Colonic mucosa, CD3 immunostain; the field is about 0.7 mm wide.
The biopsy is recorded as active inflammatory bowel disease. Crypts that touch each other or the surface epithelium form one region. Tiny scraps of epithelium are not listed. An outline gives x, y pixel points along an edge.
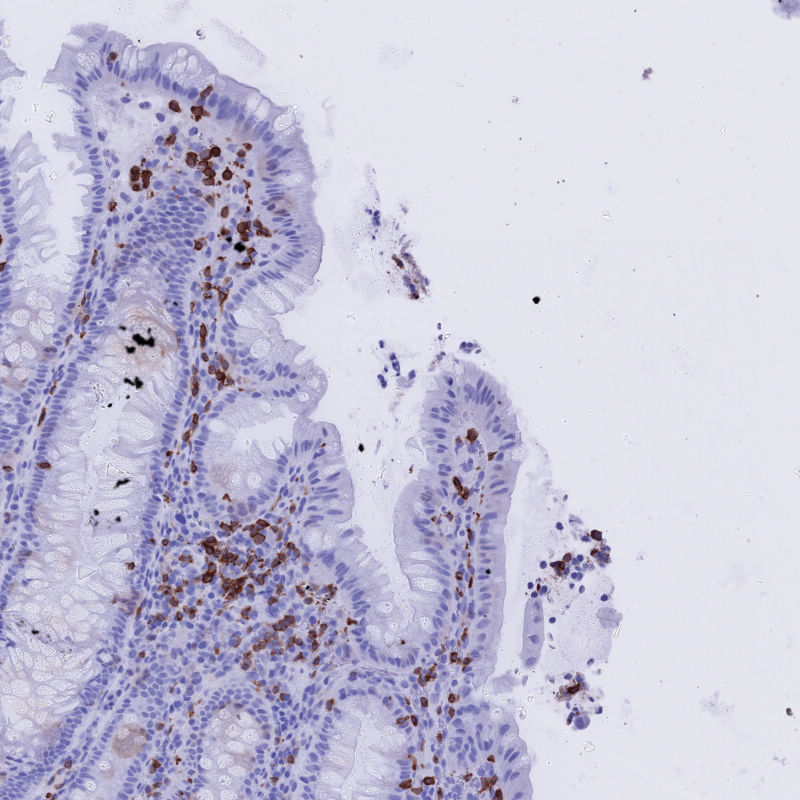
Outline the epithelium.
75,27 76,42 62,45 43,78 72,100 74,134 57,132 54,147 75,154 81,165 67,165 74,176 90,176 80,198 83,213 73,219 78,252 68,256 69,280 33,272 51,259 43,252 57,237 44,223 51,192 39,165 47,156 31,132 12,147 0,144 0,487 73,327 112,209 95,100 114,89 176,100 253,154 257,212 281,245 240,281 221,311 223,356 232,371 259,387 223,392 200,424 189,466 196,502 218,529 236,531 274,500 290,470 299,467 306,484 296,538 302,559 338,594 356,656 406,672 440,646 451,626 454,567 437,515 456,489 452,438 461,425 474,424 487,450 474,547 476,609 449,711 446,759 451,769 469,772 492,755 504,799 533,799 534,759 520,735 517,702 493,699 519,684 511,671 495,673 506,622 506,529 525,447 507,390 475,363 455,358 425,392 417,430 424,462 392,514 394,557 406,586 397,592 353,520 356,483 342,434 334,423 312,416 328,377 313,358 296,360 306,347 286,338 278,319 315,284 325,245 314,206 318,173 301,122 286,124 288,107 221,72 185,42 140,46 99,23; excluding 293,415 291,437 279,440 282,444 281,449 277,448 275,441 272,443 271,446 275,455 272,458 261,449 259,443 255,440 247,449 237,449 235,447 236,436 241,429 254,427 257,423 264,420 284,418 286,410
0,20 0,135 3,135 7,129 3,122 10,121 15,98 10,95 6,98 2,97 1,84 7,79 11,80 13,77 23,77 26,73 8,56 4,48 4,22
185,168 121,239 36,438 0,582 0,799 30,799 115,680 145,596 215,210 211,186; excluding 126,386 133,392 126,396 126,402 122,407 117,423 117,437 109,447 110,452 120,465 115,472 108,472 100,481 99,486 93,489 89,485 91,459 82,445 83,435 95,427 98,422 97,414 101,409 114,407 115,398 120,393 121,388
538,596 533,597 526,603 521,625 519,659 523,670 530,672 535,670 540,661 546,639 545,605
164,662 137,678 56,799 135,798 166,719 172,681
246,682 224,682 197,705 176,783 165,799 255,799 269,764 272,724
395,694 353,682 326,701 297,776 295,799 405,799 417,770 418,731
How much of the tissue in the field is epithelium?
About 65%.